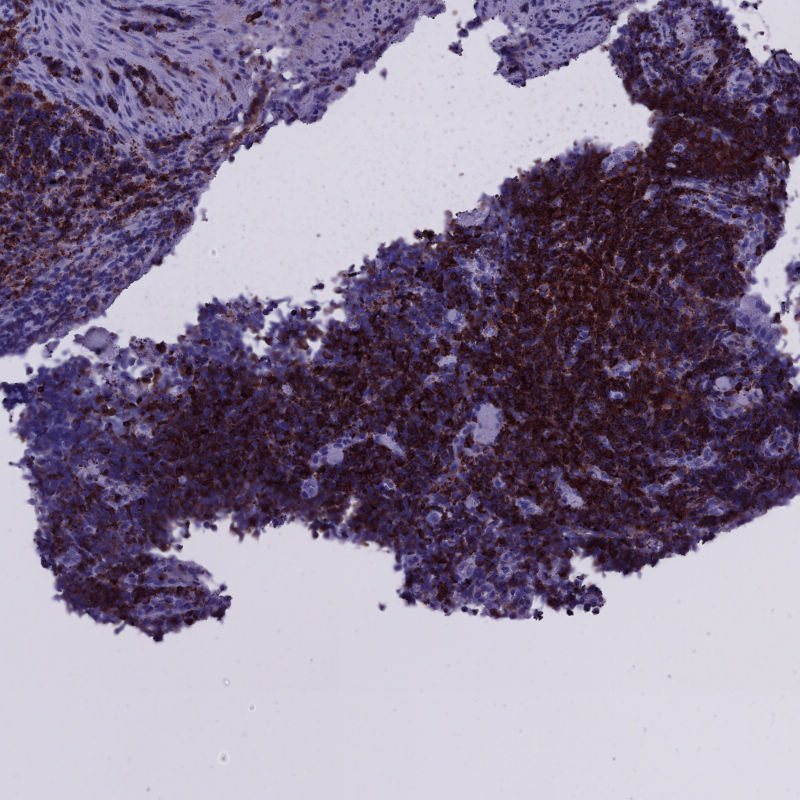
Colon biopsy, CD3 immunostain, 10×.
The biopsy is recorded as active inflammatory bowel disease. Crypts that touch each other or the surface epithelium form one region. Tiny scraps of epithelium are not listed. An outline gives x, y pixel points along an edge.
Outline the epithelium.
There is no epithelium in this field.